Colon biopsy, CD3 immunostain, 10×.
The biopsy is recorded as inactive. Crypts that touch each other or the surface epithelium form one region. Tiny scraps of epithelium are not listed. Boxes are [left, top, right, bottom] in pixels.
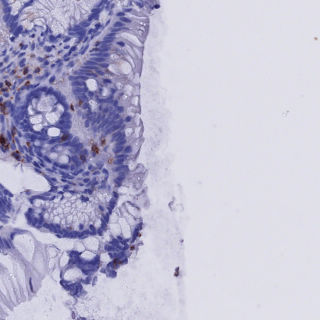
Epithelium:
[0, 0, 159, 319]
Epithelium makes up about 70% of the tissue, in 1 region, 1 cut by the border.